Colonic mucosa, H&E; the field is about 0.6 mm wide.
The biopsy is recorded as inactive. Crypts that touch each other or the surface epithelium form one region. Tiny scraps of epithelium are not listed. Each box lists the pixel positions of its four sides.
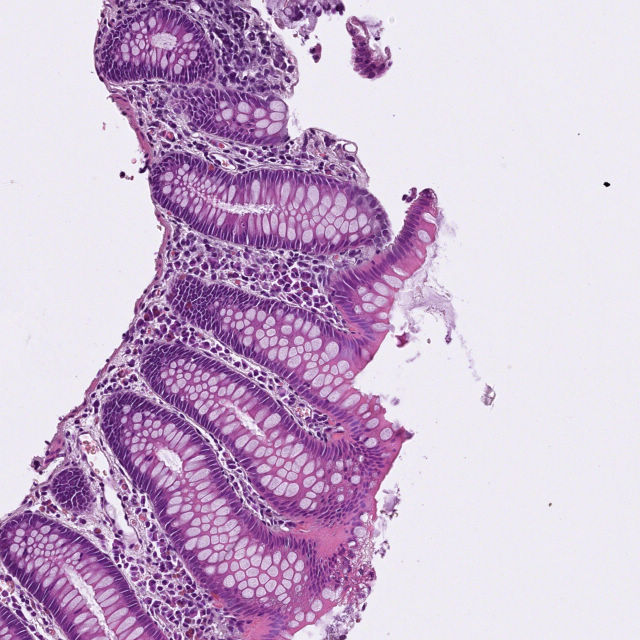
Epithelium makes up about 60% of the tissue, in 8 regions, 4 cut by the border.
Epithelium:
left=95, top=6, right=217, bottom=85
left=174, top=85, right=289, bottom=147
left=282, top=0, right=346, bottom=23
left=346, top=17, right=383, bottom=80
left=100, top=152, right=443, bottom=639
left=49, top=465, right=97, bottom=514
left=0, top=602, right=35, bottom=639
left=0, top=512, right=170, bottom=639